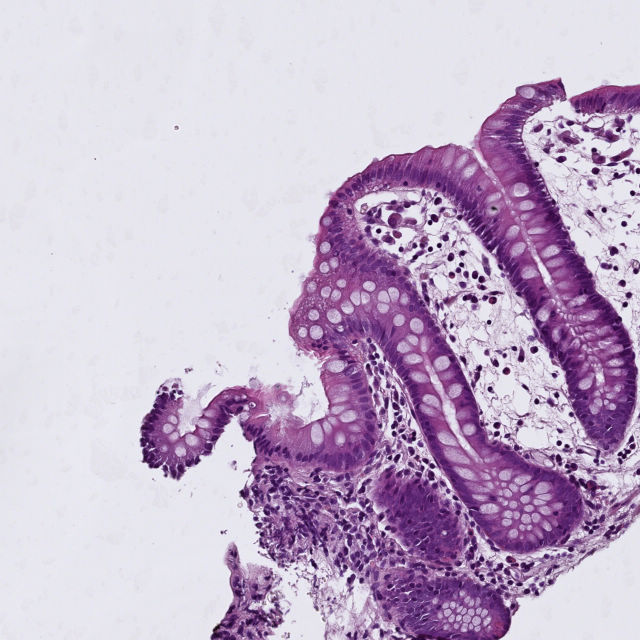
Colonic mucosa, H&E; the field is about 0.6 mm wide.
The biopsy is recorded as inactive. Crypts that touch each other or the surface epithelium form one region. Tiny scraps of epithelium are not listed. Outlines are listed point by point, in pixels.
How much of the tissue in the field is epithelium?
About 50%.
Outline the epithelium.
(639, 84) (605, 85) (571, 97) (559, 79) (526, 84) (483, 123) (475, 144) (484, 164) (460, 145) (426, 146) (377, 159) (350, 177) (319, 221) (313, 269) (289, 321) (296, 345) (321, 365) (324, 416) (311, 422) (290, 413) (274, 418) (271, 407) (291, 407) (292, 395) (238, 386) (217, 395) (184, 430) (184, 396) (164, 393) (141, 428) (146, 462) (179, 478) (212, 452) (235, 418) (265, 462) (334, 472) (363, 465) (379, 440) (357, 350) (369, 340) (407, 388) (431, 453) (484, 534) (520, 555) (557, 544) (583, 518) (579, 490) (489, 436) (438, 323) (407, 271) (366, 241) (356, 205) (394, 189) (429, 189) (446, 198) (524, 302) (541, 342) (565, 373) (586, 435) (614, 451) (638, 400) (633, 343) (576, 250) (524, 134) (530, 119) (556, 101) (585, 115) (639, 114)
(385, 472) (375, 482) (373, 498) (401, 541) (430, 562) (456, 559) (463, 547) (462, 530) (439, 496) (420, 481)
(379, 594) (384, 612) (411, 639) (501, 639) (512, 622) (498, 592) (470, 578) (425, 579) (400, 570) (385, 578)